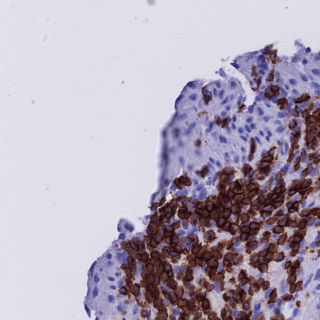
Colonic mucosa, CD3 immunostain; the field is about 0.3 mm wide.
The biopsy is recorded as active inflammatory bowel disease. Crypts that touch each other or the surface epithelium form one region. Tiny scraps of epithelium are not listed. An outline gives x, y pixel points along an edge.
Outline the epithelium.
There is no epithelium in this field.